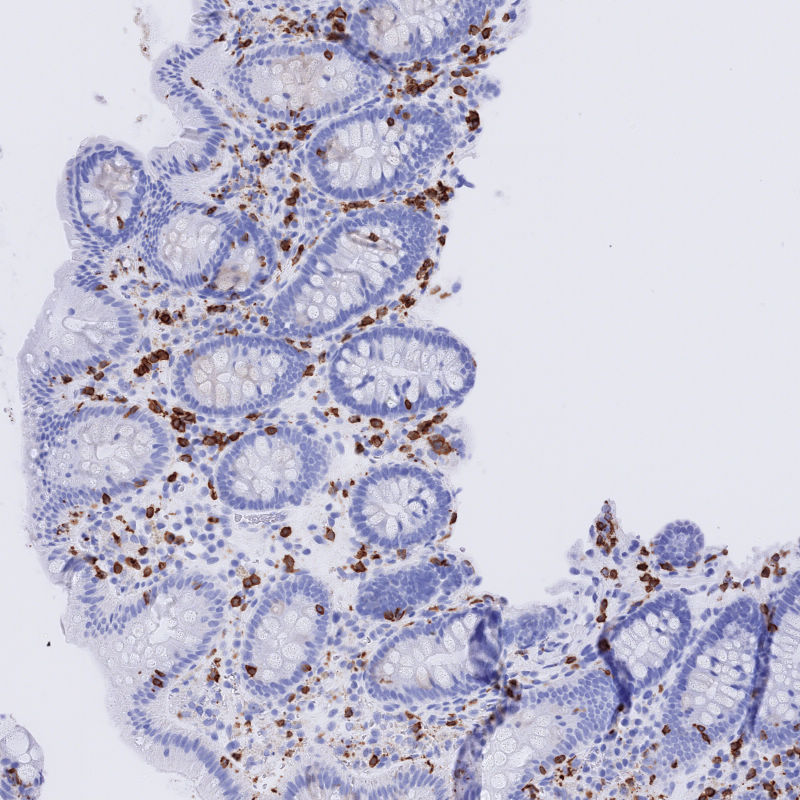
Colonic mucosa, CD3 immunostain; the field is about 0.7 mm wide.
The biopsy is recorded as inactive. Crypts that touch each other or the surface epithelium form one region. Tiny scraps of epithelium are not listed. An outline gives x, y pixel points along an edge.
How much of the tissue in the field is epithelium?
About 60%.
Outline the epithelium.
193,0 188,43 165,50 150,77 181,140 154,147 147,162 109,144 67,164 56,197 71,258 53,276 17,357 24,529 50,580 67,593 62,633 103,668 121,737 159,771 198,780 201,799 545,799 541,780 616,726 634,698 672,670 694,623 683,594 668,590 606,628 594,668 542,688 519,686 458,741 449,773 412,762 362,778 315,760 264,793 204,737 166,716 168,691 225,630 228,591 190,569 117,600 97,562 70,542 72,521 141,491 173,459 168,426 140,405 68,406 72,385 126,356 142,335 136,307 111,285 110,251 143,229 137,256 184,294 223,302 261,292 281,267 255,218 190,196 191,180 218,167 232,130 204,81 270,121 312,127 365,101 398,66 477,36 503,7 502,0 364,0 336,40 236,47 225,62 218,49 244,1 323,0; excluding 152,608 155,610 159,618 167,617 175,622 176,624 173,628 176,632 176,635 174,637 169,637 165,641 154,644 149,641 149,637 158,627 158,624 153,620 151,612
451,123 418,105 364,110 332,122 314,138 307,168 318,188 338,200 378,198 451,149 456,137
430,213 397,204 338,223 272,308 281,335 224,335 189,349 173,367 174,393 217,418 288,399 314,368 304,343 382,305 413,278 435,239
477,366 468,348 444,329 381,327 356,336 333,356 329,388 340,404 361,416 394,419 459,406 474,386
328,448 287,425 269,426 247,434 232,446 216,474 219,496 228,506 243,512 301,506 328,475 331,466; excluding 260,439 264,440 271,454 282,450 289,452 287,459 280,459 278,461 278,476 270,482 271,491 268,495 263,490 258,491 256,489 255,483 258,479 258,473 249,468 250,455 257,451 257,444
429,471 408,464 373,467 356,481 349,516 368,544 385,551 411,550 433,538 456,516 452,496
309,571 266,590 246,626 242,677 246,691 255,698 278,697 295,686 326,648 333,594; excluding 294,611 300,618 306,618 310,625 304,633 299,633 294,638 301,648 301,655 295,660 282,657 280,665 273,667 267,661 267,655 274,650 264,638 270,634 266,625 275,623 281,626 288,613
457,570 434,559 411,569 380,573 360,587 356,608 362,616 374,620 401,618 426,604 442,584 453,591
566,610 557,603 506,618 491,608 470,607 405,628 366,665 369,692 402,705 467,695 497,679 506,649 532,645 557,630; excluding 393,655 397,653 402,656 410,654 415,650 421,650 424,641 429,642 433,655 440,653 449,655 459,651 466,652 466,658 461,664 451,667 447,666 444,669 448,680 446,683 442,683 431,669 426,671 424,677 414,672 410,677 403,678 401,676 401,665 392,660
799,573 770,601 736,599 705,632 662,708 661,739 644,758 652,782 692,771 744,714 767,751 799,741
699,529 690,523 681,522 672,523 664,529 653,544 658,565 664,570 691,567 704,547 704,536
17,724 0,741 0,798 39,799 45,783 44,755 32,734
774,788 768,786 757,786 754,788 745,789 739,793 734,799 776,799